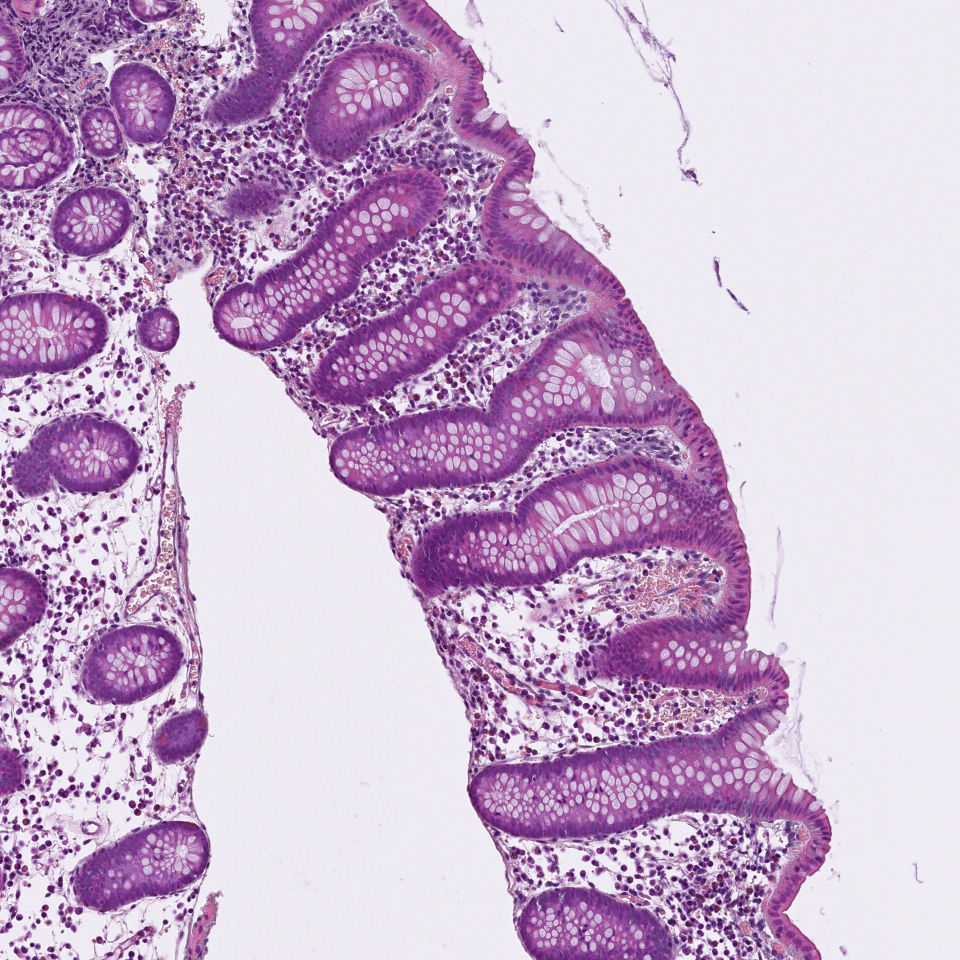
Colon biopsy, H&E, 10×.
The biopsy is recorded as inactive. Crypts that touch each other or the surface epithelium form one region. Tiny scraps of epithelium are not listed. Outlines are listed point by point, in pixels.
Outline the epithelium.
(0, 104) (0, 190) (30, 192) (70, 168) (74, 143) (49, 112) (25, 102)
(0, 12) (0, 93) (15, 86) (27, 68) (21, 41)
(13, 0) (15, 10) (22, 17) (30, 17) (36, 14) (45, 2) (45, 0)
(161, 74) (142, 63) (122, 66) (110, 82) (114, 109) (92, 108) (80, 121) (81, 139) (93, 155) (107, 158) (118, 153) (126, 137) (146, 145) (164, 137) (177, 101)
(128, 0) (135, 16) (148, 22) (165, 19) (179, 5) (177, 0)
(252, 0) (256, 66) (205, 113) (208, 122) (236, 126) (267, 115) (325, 33) (386, 1) (437, 52) (438, 66) (380, 43) (335, 58) (305, 118) (314, 151) (346, 160) (372, 135) (418, 111) (442, 78) (450, 80) (454, 130) (501, 161) (482, 215) (491, 247) (527, 274) (593, 294) (590, 311) (551, 334) (494, 389) (486, 409) (439, 409) (351, 430) (332, 446) (333, 474) (373, 497) (465, 489) (515, 474) (545, 440) (569, 427) (667, 428) (690, 454) (687, 471) (623, 456) (545, 482) (514, 511) (447, 519) (418, 545) (414, 581) (436, 597) (449, 588) (536, 586) (583, 559) (651, 547) (699, 551) (725, 571) (721, 596) (682, 615) (627, 628) (592, 664) (608, 680) (635, 677) (727, 696) (766, 693) (710, 735) (490, 765) (468, 787) (472, 806) (489, 826) (529, 840) (602, 838) (681, 813) (797, 822) (804, 828) (803, 845) (785, 866) (765, 916) (790, 959) (822, 959) (786, 911) (825, 862) (832, 828) (821, 801) (762, 748) (786, 715) (790, 680) (778, 657) (747, 648) (748, 547) (721, 449) (697, 405) (671, 375) (621, 282) (530, 195) (533, 148) (489, 107) (481, 60) (425, 0); excluding (585, 357) (591, 355) (594, 358) (601, 359) (610, 375) (609, 386) (601, 386) (591, 379) (589, 376) (589, 371) (583, 365) (583, 360)
(111, 187) (78, 190) (58, 207) (51, 230) (64, 251) (90, 258) (106, 253) (125, 236) (132, 223) (128, 199)
(440, 182) (427, 172) (401, 170) (370, 183) (334, 210) (298, 253) (253, 283) (228, 290) (213, 310) (218, 335) (247, 352) (292, 340) (350, 296) (368, 264) (437, 214) (444, 198)
(285, 191) (276, 184) (250, 182) (233, 191) (228, 196) (224, 208) (229, 216) (236, 220) (265, 217) (283, 203)
(101, 309) (81, 297) (51, 291) (1, 301) (0, 379) (62, 373) (89, 361) (109, 336)
(157, 307) (146, 313) (139, 321) (138, 336) (146, 348) (164, 353) (176, 345) (180, 336) (180, 323) (172, 311)
(516, 280) (484, 262) (443, 276) (392, 314) (344, 337) (313, 373) (313, 392) (346, 406) (381, 397) (430, 369) (517, 293)
(140, 448) (116, 422) (74, 416) (47, 426) (14, 463) (12, 481) (19, 492) (32, 498) (49, 491) (55, 482) (73, 493) (106, 493) (121, 487) (133, 475)
(0, 566) (0, 651) (42, 618) (48, 601) (44, 586) (33, 575)
(178, 638) (162, 626) (145, 624) (108, 633) (88, 654) (82, 671) (86, 687) (97, 699) (124, 706) (161, 691) (184, 662)
(4, 748) (0, 748) (0, 796) (13, 792) (20, 785) (24, 775) (18, 756)
(199, 710) (177, 715) (158, 730) (152, 739) (152, 748) (163, 762) (172, 764) (182, 761) (202, 746) (207, 736) (207, 721)
(206, 833) (190, 822) (168, 820) (97, 851) (83, 863) (74, 880) (79, 901) (99, 911) (113, 911) (146, 897) (184, 889) (209, 866) (211, 848)
(518, 920) (519, 937) (536, 959) (673, 958) (672, 938) (654, 915) (595, 889) (543, 892)
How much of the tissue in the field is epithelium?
About 45%.